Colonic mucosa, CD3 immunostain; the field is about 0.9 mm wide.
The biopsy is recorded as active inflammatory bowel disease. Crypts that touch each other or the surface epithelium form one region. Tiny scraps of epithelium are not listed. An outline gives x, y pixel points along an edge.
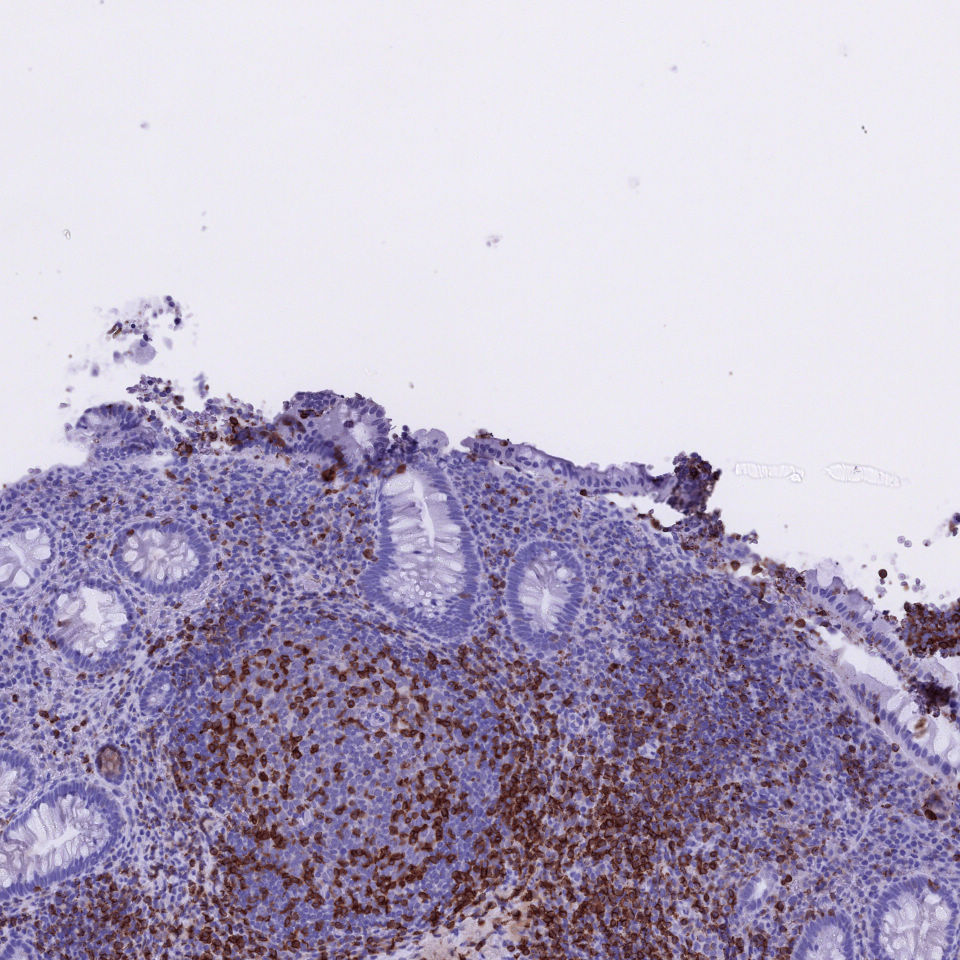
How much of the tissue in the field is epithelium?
About 20%.
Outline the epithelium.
141,408 126,403 97,405 78,419 76,439 87,446 86,464 129,463 157,449 157,436
298,392 289,404 306,431 285,455 328,460 377,477 379,546 359,580 363,597 443,639 466,634 480,562 441,465 445,434 412,434 406,426 390,440 390,421 372,400 331,390; excluding 385,485 390,480 406,473 416,476 425,488 426,502 435,524 455,524 460,528 460,531 458,533 439,532 434,540 435,545 431,547 428,538 420,535 422,531 420,526 421,510 413,501 405,499 404,494 401,492 395,495 387,495 384,490
462,442 463,447 475,457 516,464 533,472 549,472 600,493 635,498 648,496 656,501 665,497 674,486 669,473 654,477 643,464 632,463 623,470 612,465 600,471 595,463 583,468 548,455 534,446 512,444 508,440 495,438 484,429 479,430 474,438 469,437
40,520 11,522 0,530 1,595 21,596 44,576 55,559 57,537; excluding 3,539 17,539 17,544 23,549 25,549 28,545 31,546 31,549 26,556 28,560 35,563 34,572 32,575 20,564 17,557 10,556 8,554 9,549 7,547 2,548 0,546 0,542
49,594 34,622 39,636 78,669 100,675 121,669 136,627 136,612 123,590 86,578; excluding 81,587 99,590 116,597 123,606 128,621 115,629 116,635 111,641 106,642 98,638 89,642 93,634 92,626 81,618 81,613 85,609 85,602 80,592
126,528 114,541 111,557 126,579 147,592 166,597 188,594 211,573 211,549 188,523 163,519
540,540 515,557 506,600 516,636 535,651 552,653 570,642 584,606 586,583 583,568 571,552 558,543; excluding 522,597 527,596 539,598 543,595 543,590 548,589 552,595 562,600 561,603 555,602 552,605 553,609 551,614 557,619 557,621 553,622 548,619 543,619 539,606 523,603
806,569 804,586 808,600 851,627 900,671 920,682 932,702 940,706 956,726 959,735 959,675 955,676 936,661 920,659 894,637 874,603 842,577 824,573 819,567
111,794 73,781 18,813 37,772 27,755 0,752 0,778 17,772 8,789 12,798 6,802 0,796 0,903 79,875 114,849 126,822; excluding 41,804 48,806 53,820 62,824 68,820 76,829 81,831 78,836 79,843 76,853 59,866 54,863 54,853 52,851 44,857 29,855 37,837 27,826 27,821 32,816 33,811 38,809
167,673 156,673 140,693 141,709 145,715 152,718 166,708 176,692 176,679
831,661 834,673 855,704 918,763 949,780 959,775 959,738 950,735 947,744 937,750 938,723 918,710 912,696 858,671 850,663 838,659
949,890 928,877 915,876 878,896 869,922 874,959 950,959 956,948 959,906
0,954 0,959 36,959 34,949 20,938 11,940
792,957 856,959 854,926 851,920 841,912 821,911 806,926